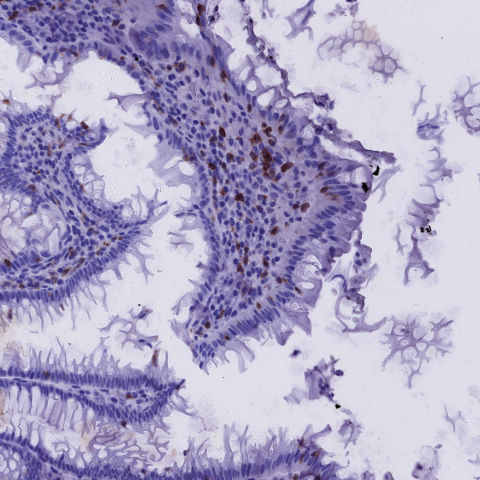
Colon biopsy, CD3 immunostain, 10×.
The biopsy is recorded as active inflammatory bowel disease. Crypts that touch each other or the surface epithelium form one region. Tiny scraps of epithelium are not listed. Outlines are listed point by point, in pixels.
Epithelium:
(0, 17) (0, 40) (16, 49) (15, 64) (22, 72) (30, 72) (33, 88) (60, 86) (74, 67) (91, 55) (128, 75) (138, 90) (118, 94) (115, 99) (123, 111) (134, 109) (136, 118) (142, 121) (128, 122) (127, 127) (145, 139) (155, 139) (155, 156) (149, 166) (165, 186) (185, 186) (189, 190) (187, 196) (182, 195) (174, 203) (160, 200) (156, 191) (151, 196) (138, 191) (119, 200) (110, 199) (91, 154) (115, 132) (104, 119) (90, 123) (77, 119) (72, 112) (58, 113) (55, 95) (48, 95) (44, 103) (35, 107) (13, 95) (2, 95) (0, 278) (57, 259) (71, 237) (60, 211) (15, 168) (17, 139) (24, 128) (43, 123) (68, 140) (70, 147) (63, 160) (62, 174) (73, 196) (88, 213) (120, 235) (113, 245) (89, 259) (55, 288) (0, 291) (0, 341) (14, 326) (24, 322) (43, 327) (67, 313) (73, 316) (86, 301) (104, 303) (110, 278) (120, 280) (122, 269) (132, 264) (131, 258) (142, 272) (146, 270) (148, 256) (142, 249) (149, 246) (154, 225) (171, 214) (179, 221) (169, 232) (173, 247) (188, 246) (187, 235) (192, 231) (204, 243) (204, 259) (196, 265) (199, 274) (191, 280) (191, 289) (173, 306) (174, 317) (170, 321) (172, 331) (188, 343) (194, 362) (207, 374) (211, 366) (228, 363) (229, 352) (241, 364) (253, 358) (252, 340) (262, 344) (274, 341) (282, 346) (297, 329) (310, 335) (311, 314) (322, 297) (324, 285) (331, 282) (335, 284) (333, 313) (344, 335) (370, 334) (389, 325) (383, 342) (389, 347) (387, 361) (399, 354) (402, 364) (412, 362) (404, 356) (408, 349) (413, 349) (416, 357) (423, 353) (429, 343) (417, 320) (391, 316) (369, 323) (367, 297) (363, 293) (376, 272) (373, 248) (363, 241) (364, 216) (377, 185) (399, 172) (397, 156) (392, 151) (373, 149) (350, 138) (336, 120) (299, 104) (301, 97) (290, 88) (290, 73) (268, 51) (264, 40) (251, 35) (247, 42) (252, 52) (232, 65) (235, 50) (212, 30) (207, 0) (142, 0) (140, 18) (130, 31) (136, 48) (150, 59) (186, 60) (215, 70) (247, 109) (281, 140) (313, 183) (311, 208) (288, 240) (271, 290) (253, 308) (214, 335) (194, 342) (189, 339) (190, 330) (217, 283) (223, 260) (220, 235) (211, 214) (210, 180) (198, 154) (159, 118) (153, 109) (154, 92) (136, 68) (114, 50) (95, 40) (42, 49)
(437, 113) (431, 117) (426, 117) (417, 125) (416, 135) (424, 142) (433, 142) (442, 145) (444, 143) (443, 118) (441, 114)
(440, 158) (434, 161) (431, 173) (424, 178) (421, 184) (427, 196) (422, 200) (413, 198) (406, 209) (406, 216) (402, 222) (409, 230) (411, 248) (407, 255) (408, 263) (411, 267) (418, 266) (426, 271) (430, 267) (424, 258) (422, 245) (432, 236) (432, 225) (436, 221) (441, 210) (441, 205) (445, 200) (439, 192) (438, 187) (452, 176) (452, 172)
(0, 348) (0, 479) (40, 479) (47, 464) (90, 479) (377, 479) (348, 472) (321, 444) (330, 426) (293, 438) (270, 429) (255, 441) (246, 427) (225, 425) (216, 455) (209, 440) (192, 437) (171, 451) (168, 419) (189, 413) (186, 381) (161, 358) (159, 337) (140, 329) (147, 307) (113, 317) (79, 359) (62, 345); excluding (51, 384) (63, 383) (115, 391) (146, 391) (152, 394) (152, 398) (148, 404) (140, 406) (116, 405) (54, 387); excluding (115, 326) (117, 328) (114, 339) (119, 349) (126, 351) (149, 351) (151, 353) (149, 362) (143, 368) (136, 368) (129, 364) (121, 365) (110, 353) (111, 347) (107, 341)
Epithelium makes up about 60% of the tissue, in 4 regions, 2 cut by the border.